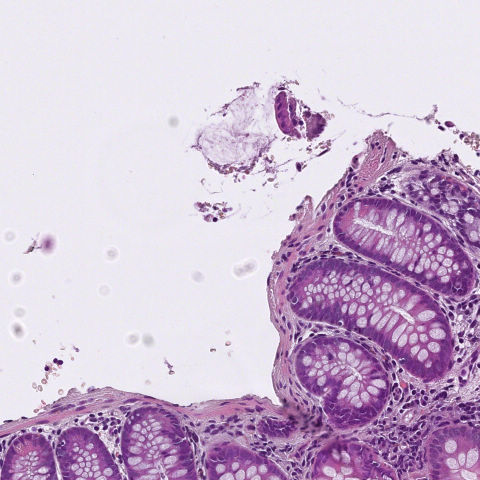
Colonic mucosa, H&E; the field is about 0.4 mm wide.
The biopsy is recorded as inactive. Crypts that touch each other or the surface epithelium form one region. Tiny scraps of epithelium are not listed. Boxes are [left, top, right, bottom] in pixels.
Epithelium makes up about 50% of the tissue, in 12 regions, 6 cut by the border.
Epithelium:
[275, 90, 301, 138]
[302, 111, 325, 140]
[333, 196, 477, 298]
[401, 170, 479, 251]
[286, 258, 455, 381]
[295, 335, 392, 430]
[0, 427, 123, 479]
[121, 405, 198, 479]
[206, 441, 289, 479]
[259, 419, 299, 440]
[310, 440, 401, 479]
[408, 425, 479, 479]